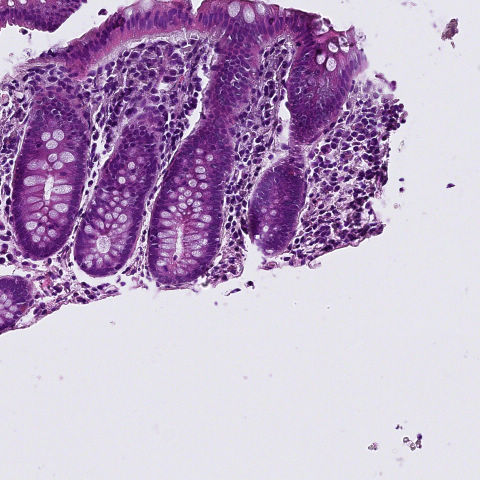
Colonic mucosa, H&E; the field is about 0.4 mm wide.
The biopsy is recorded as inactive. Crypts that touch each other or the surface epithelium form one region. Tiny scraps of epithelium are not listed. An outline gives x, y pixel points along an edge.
Epithelium makes up about 50% of the tissue, in 5 regions, 3 cut by the border.
Epithelium:
0,34 7,26 43,32 57,30 84,0 1,0
46,91 33,102 13,174 11,199 17,243 37,260 55,254 72,232 86,183 90,143 79,106 62,95 50,97
47,53 48,60 79,75 115,49 143,38 188,32 214,42 217,61 206,92 206,113 172,160 149,224 148,268 158,283 169,287 203,276 219,250 225,185 234,165 235,114 248,100 263,49 276,39 295,47 287,82 287,155 264,174 248,212 250,238 268,255 280,253 295,235 306,199 305,147 340,114 368,63 353,26 336,30 327,18 258,0 205,0 195,9 189,0 137,0
149,112 124,128 77,233 74,259 92,277 115,274 135,250 160,162 154,118
21,277 0,279 0,335 13,330 31,305 32,288